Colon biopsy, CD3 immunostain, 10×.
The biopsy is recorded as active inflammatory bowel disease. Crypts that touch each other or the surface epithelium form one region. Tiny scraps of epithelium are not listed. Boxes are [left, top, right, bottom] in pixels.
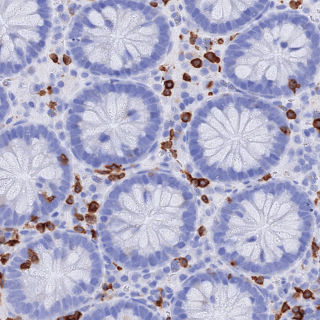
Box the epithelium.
[0, 123, 73, 228]
[0, 0, 52, 78]
[66, 0, 172, 168]
[183, 0, 319, 183]
[0, 231, 103, 319]
[97, 169, 198, 270]
[211, 179, 314, 276]
[82, 299, 160, 319]
[172, 270, 268, 319]
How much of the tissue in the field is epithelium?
About 65%.